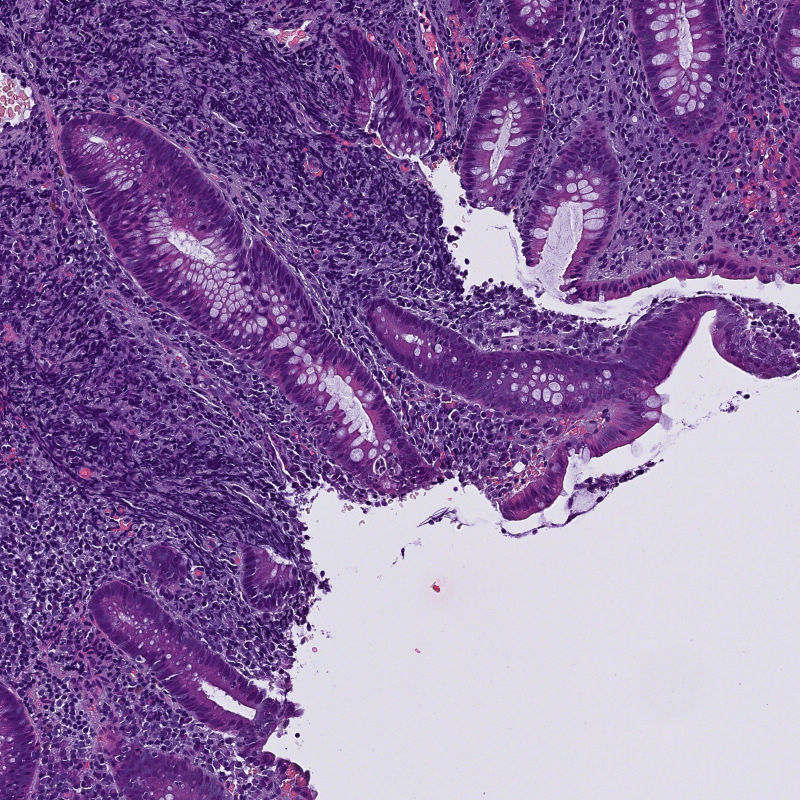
Colon biopsy, H&E, 10×.
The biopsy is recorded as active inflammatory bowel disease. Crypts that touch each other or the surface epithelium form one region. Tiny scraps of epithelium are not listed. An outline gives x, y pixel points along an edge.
Epithelium:
63,127 62,160 114,252 150,295 279,386 319,445 362,484 401,496 430,483 431,471 383,391 326,330 297,277 245,234 187,155 120,115 85,112
341,29 335,41 349,79 346,114 351,130 377,133 388,150 399,156 425,152 432,140 431,130 406,106 401,74 392,58 349,26
448,0 454,13 462,20 473,21 477,18 480,8 480,0
517,61 488,82 464,144 460,182 467,200 477,208 506,210 526,178 542,133 544,109 527,67
504,0 509,24 529,41 546,41 563,23 567,0
520,228 525,262 535,268 561,208 570,203 582,207 581,236 563,277 563,289 572,303 615,301 673,278 685,281 718,276 770,283 779,275 786,283 799,285 799,266 771,267 725,253 713,253 698,260 664,260 629,276 593,280 593,263 608,244 617,221 623,182 604,127 595,120 576,134 551,168
631,0 648,88 659,114 680,138 706,137 723,114 727,49 717,0
799,1 787,11 783,18 775,52 783,74 799,84
799,371 795,316 781,306 737,295 690,298 639,324 622,351 609,361 548,351 484,352 386,298 370,300 365,306 366,322 384,349 427,383 516,415 577,417 605,406 612,409 606,425 595,433 570,436 556,448 541,475 501,506 508,522 523,521 549,508 564,491 573,458 588,463 633,443 660,421 664,398 657,388 708,312 714,312 709,328 712,344 727,362 764,379
93,596 90,609 99,628 120,649 143,661 182,707 209,727 230,734 248,764 274,768 285,776 291,799 317,799 299,765 264,748 277,727 286,728 301,714 294,703 270,697 130,585 113,582; excluding 203,685 207,684 215,690 222,691 226,696 230,697 240,706 253,710 253,716 249,718 237,712 225,709 212,699 211,696 203,688
144,550 142,555 144,563 160,578 169,583 176,583 184,578 187,570 179,553 164,545 152,545
247,543 242,549 241,582 245,595 258,610 274,611 300,588 299,570 277,560 260,545
0,683 0,799 28,799 39,761 37,739 24,708
115,769 126,799 232,799 214,776 171,755 134,748
Epithelium makes up about 30% of the tissue, in 14 regions, 9 cut by the border.